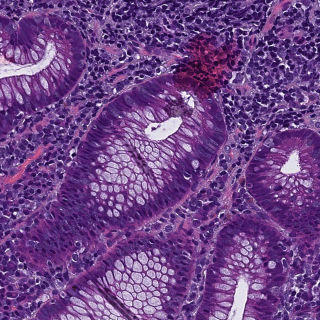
Colonic mucosa, H&E; the field is about 0.3 mm wide.
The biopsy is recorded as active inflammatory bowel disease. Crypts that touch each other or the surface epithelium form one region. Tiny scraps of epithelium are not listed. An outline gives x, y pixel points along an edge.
Epithelium makes up about 50% of the tissue, in 5 regions, 4 cut by the border.
Epithelium:
(57, 15) (36, 14) (18, 23) (0, 16) (0, 60) (5, 65) (48, 62) (34, 74) (0, 78) (0, 139) (24, 116) (62, 99) (85, 69) (81, 35)
(205, 82) (167, 74) (111, 102) (80, 144) (56, 199) (21, 237) (24, 256) (36, 266) (58, 264) (102, 233) (136, 229) (195, 191) (228, 136); excluding (181, 120) (178, 128) (164, 139) (151, 139) (146, 133) (146, 129) (150, 124) (154, 123) (159, 126) (172, 118) (179, 118)
(192, 245) (178, 233) (125, 240) (31, 319) (176, 319) (192, 278)
(277, 230) (259, 218) (244, 215) (223, 228) (217, 237) (201, 305) (194, 319) (232, 319) (240, 280) (247, 284) (241, 319) (275, 319) (285, 295) (287, 279) (285, 254)
(293, 128) (265, 139) (245, 181) (272, 218) (310, 245) (319, 239) (319, 136)